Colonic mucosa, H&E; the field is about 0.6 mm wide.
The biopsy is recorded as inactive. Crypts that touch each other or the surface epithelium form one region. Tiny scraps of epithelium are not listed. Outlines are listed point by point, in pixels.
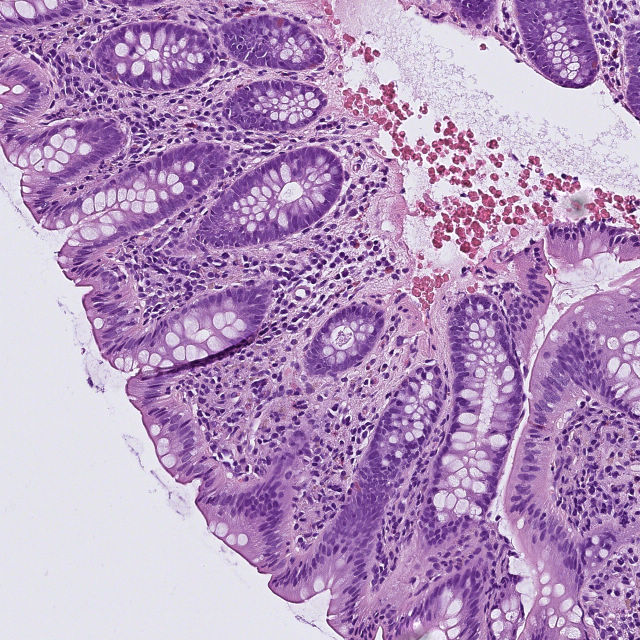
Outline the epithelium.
(0, 0) (3, 153) (23, 174) (20, 193) (34, 219) (50, 231) (70, 229) (58, 253) (59, 265) (69, 279) (89, 288) (82, 302) (94, 340) (110, 366) (130, 374) (127, 392) (162, 467) (182, 485) (199, 481) (195, 504) (213, 534) (269, 575) (270, 589) (288, 602) (301, 604) (327, 590) (328, 622) (344, 639) (375, 639) (379, 630) (382, 639) (424, 639) (434, 630) (445, 639) (594, 639) (588, 618) (597, 611) (587, 586) (611, 562) (622, 538) (610, 524) (582, 532) (566, 524) (549, 499) (557, 421) (577, 399) (593, 396) (639, 422) (639, 266) (617, 288) (574, 303) (546, 333) (535, 358) (529, 414) (503, 497) (505, 518) (534, 573) (531, 607) (526, 608) (519, 590) (524, 580) (520, 574) (504, 577) (489, 598) (490, 569) (482, 560) (415, 598) (372, 597) (374, 546) (386, 506) (444, 409) (439, 371) (422, 366) (397, 387) (340, 514) (309, 551) (297, 553) (291, 522) (300, 468) (295, 457) (283, 453) (262, 480) (232, 481) (206, 450) (192, 414) (172, 395) (177, 376) (222, 360) (256, 339) (272, 301) (268, 288) (235, 286) (212, 293) (146, 327) (138, 323) (129, 285) (104, 261) (109, 248) (155, 226) (206, 191) (222, 174) (228, 153) (217, 144) (182, 145) (79, 196) (66, 197) (71, 181) (120, 149) (123, 133) (101, 119) (35, 128) (49, 99) (47, 81) (33, 64) (14, 54) (7, 37) (16, 30) (71, 19) (81, 12) (83, 1)
(96, 51) (102, 70) (111, 79) (160, 93) (196, 82) (209, 72) (214, 58) (203, 32) (165, 21) (121, 27)
(220, 29) (220, 39) (229, 53) (253, 68) (307, 71) (317, 67) (326, 54) (306, 26) (280, 16) (238, 18)
(224, 105) (225, 117) (249, 131) (284, 133) (311, 125) (328, 100) (312, 84) (272, 79) (239, 87)
(446, 0) (459, 17) (474, 26) (491, 20) (499, 0)
(513, 0) (526, 54) (534, 66) (567, 89) (592, 84) (600, 60) (588, 27) (585, 0)
(629, 27) (625, 37) (625, 59) (626, 60) (627, 78) (628, 79) (626, 99) (631, 113) (639, 121) (639, 21)
(342, 162) (327, 149) (311, 146) (256, 167) (203, 217) (196, 243) (235, 250) (270, 244) (306, 229) (339, 197) (346, 174)
(639, 235) (608, 221) (557, 221) (512, 257) (515, 294) (503, 311) (482, 294) (465, 296) (451, 309) (452, 413) (416, 525) (417, 550) (426, 555) (452, 545) (493, 505) (523, 416) (522, 366) (552, 302) (552, 262) (564, 270) (599, 255) (639, 260); excluding (490, 381) (496, 388) (497, 400) (492, 403) (493, 410) (489, 418) (489, 425) (484, 432) (481, 432) (478, 430) (478, 425) (481, 421) (480, 415) (483, 413) (484, 410) (484, 392) (486, 390) (485, 384) (487, 381)
(384, 312) (377, 306) (358, 303) (332, 315) (304, 356) (308, 374) (327, 379) (358, 366) (374, 349) (383, 331)
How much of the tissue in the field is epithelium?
About 50%.